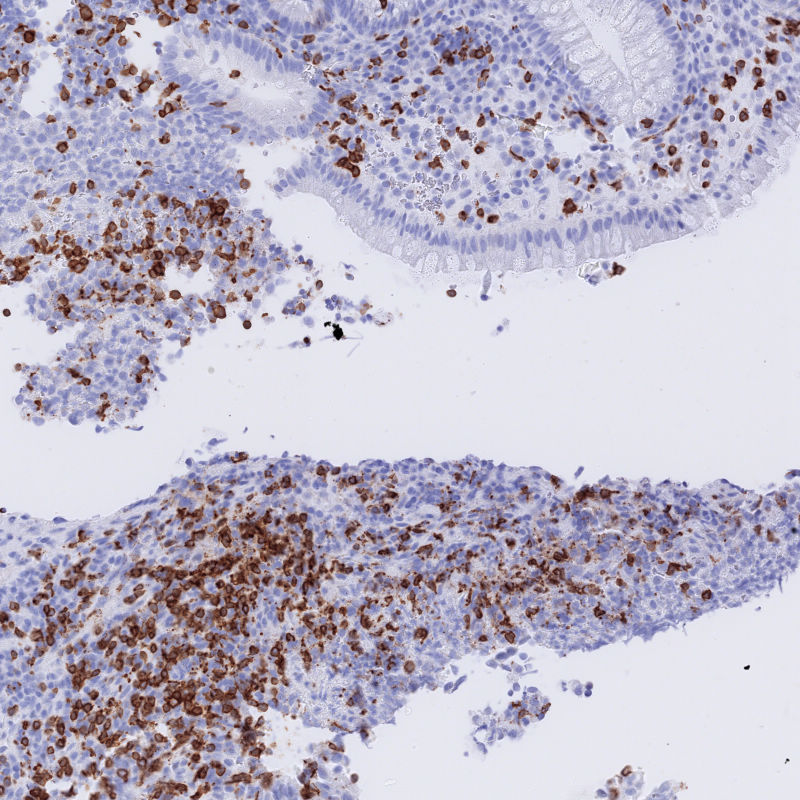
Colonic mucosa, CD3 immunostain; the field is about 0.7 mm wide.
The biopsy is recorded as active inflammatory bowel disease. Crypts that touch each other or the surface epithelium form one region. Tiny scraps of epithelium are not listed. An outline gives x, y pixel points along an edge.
Epithelium:
(161, 46) (168, 89) (223, 141) (262, 147) (314, 138) (339, 97) (309, 62) (236, 29) (181, 23); excluding (241, 87) (250, 76) (253, 76) (264, 82) (273, 82) (278, 89) (292, 89) (293, 91) (289, 94) (291, 98) (288, 100) (270, 100) (263, 103) (256, 98) (249, 97) (242, 91)
(255, 0) (263, 16) (288, 35) (312, 36) (341, 20) (368, 39) (408, 28) (442, 0)
(799, 75) (788, 76) (774, 95) (765, 100) (753, 139) (714, 189) (686, 189) (658, 204) (628, 205) (609, 214) (584, 216) (569, 222) (513, 225) (484, 232) (458, 231) (428, 215) (391, 203) (362, 177) (318, 154) (302, 154) (287, 169) (277, 168) (277, 178) (269, 188) (278, 199) (294, 192) (323, 198) (336, 208) (336, 217) (363, 242) (413, 268) (421, 260) (422, 274) (426, 272) (429, 254) (429, 261) (434, 255) (437, 257) (436, 263) (428, 266) (435, 273) (440, 270) (450, 273) (452, 268) (447, 259) (452, 260) (454, 255) (458, 272) (469, 270) (472, 264) (475, 271) (485, 269) (482, 294) (486, 296) (493, 271) (499, 270) (496, 276) (502, 279) (507, 271) (525, 273) (545, 266) (566, 269) (590, 260) (608, 260) (625, 254) (627, 247) (635, 252) (703, 230) (704, 221) (715, 212) (708, 198) (715, 200) (721, 218) (727, 218) (737, 208) (752, 205) (752, 192) (764, 180) (770, 183) (774, 179) (773, 169) (779, 165) (786, 170) (789, 167) (788, 160) (780, 158) (778, 148) (784, 146) (783, 154) (788, 156) (791, 144) (787, 140) (795, 142) (799, 138)
(489, 0) (519, 25) (557, 77) (569, 83) (608, 132) (622, 124) (639, 146) (664, 131) (683, 112) (689, 96) (689, 50) (664, 0) (590, 0) (586, 4) (627, 24) (621, 39) (627, 76) (602, 49) (577, 63) (570, 60) (576, 52) (596, 47) (570, 0)
(322, 798) (309, 788) (302, 788) (297, 783) (290, 779) (285, 778) (280, 774) (274, 774) (269, 772) (256, 783) (239, 784) (228, 782) (222, 788) (202, 798) (188, 798) (186, 796) (179, 796) (173, 799) (322, 799)
Epithelium makes up about 15% of the tissue, in 5 regions, 4 cut by the border.